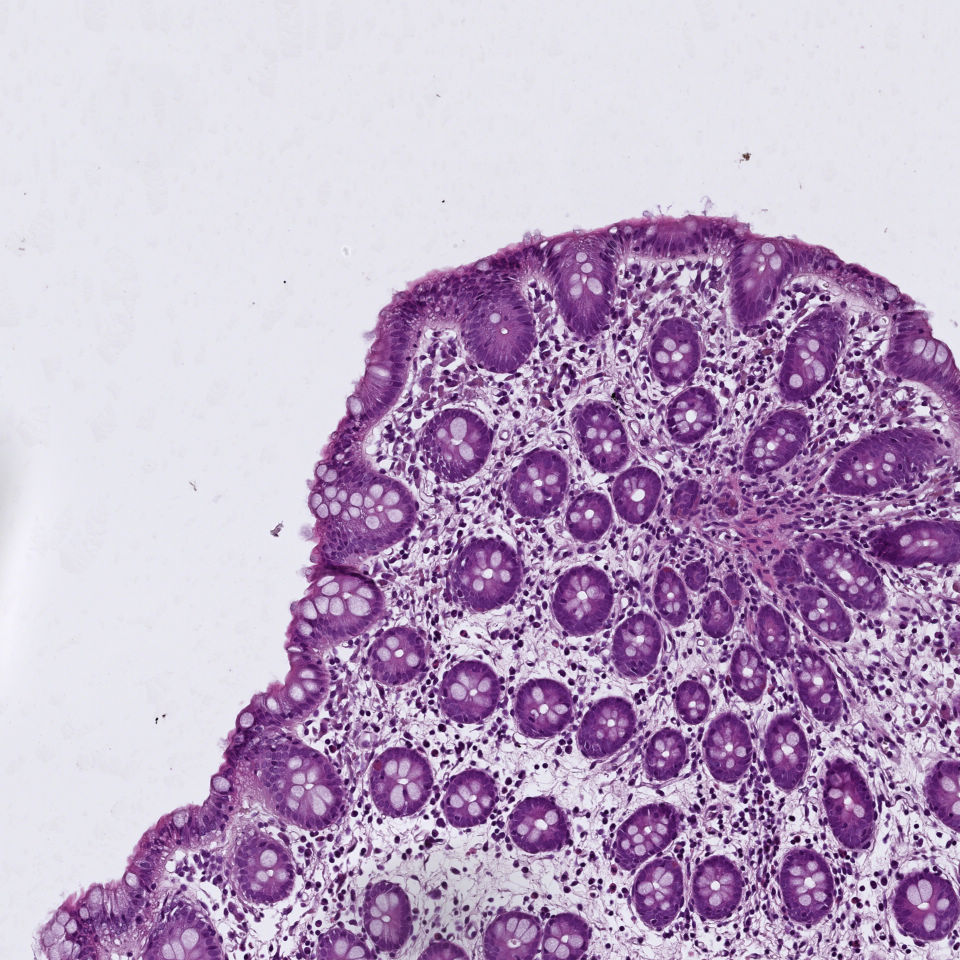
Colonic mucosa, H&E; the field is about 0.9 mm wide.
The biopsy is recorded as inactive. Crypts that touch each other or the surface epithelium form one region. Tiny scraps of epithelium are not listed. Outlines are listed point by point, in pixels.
Epithelium:
950,348 934,336 914,300 899,288 879,287 879,275 820,245 764,237 745,223 722,216 629,219 590,232 534,237 469,265 431,273 397,294 380,314 364,374 314,470 307,503 315,519 311,564 303,570 306,594 292,608 287,631 289,673 283,682 255,695 237,717 206,800 176,809 148,830 120,879 94,884 59,908 40,934 46,957 224,959 212,923 182,900 166,906 165,918 151,929 143,923 140,911 157,896 167,864 177,852 223,841 247,805 262,804 283,821 306,830 321,830 337,820 345,805 341,779 321,753 293,740 285,730 304,720 327,693 326,652 367,631 384,611 383,593 359,565 396,544 415,524 412,493 374,468 366,443 401,395 412,350 424,333 434,328 455,330 477,362 491,372 507,374 527,361 537,340 524,295 529,280 544,282 567,327 589,339 608,324 617,271 628,259 720,260 729,276 731,312 743,326 764,318 789,281 815,277 888,321 887,368 903,380 924,385 941,401 954,446 959,444 959,368
682,319 664,323 650,347 649,364 659,380 670,387 691,379 701,358 700,337 694,326
842,309 826,305 817,310 787,340 779,391 788,401 808,399 833,375 848,331 848,317
452,408 437,414 426,425 420,444 429,468 442,479 459,483 484,466 494,437 482,418 467,409
550,450 530,452 509,481 507,495 518,512 530,518 539,518 562,503 569,487 570,470 566,461
593,491 585,491 576,497 565,514 568,531 576,539 586,543 601,538 614,519 606,496
589,402 575,418 578,445 594,469 612,473 630,457 629,436 618,413 606,402
644,466 625,471 613,487 613,501 619,515 633,524 642,523 652,515 662,490 656,473
702,387 692,387 680,393 668,406 666,428 679,443 700,441 716,426 718,403 715,396
693,480 681,485 675,491 671,500 671,511 680,521 685,521 693,515 700,500 700,486
721,493 713,500 712,510 720,518 732,519 736,516 739,510 739,502 737,498 731,493
796,410 773,413 753,432 746,443 743,463 749,474 756,477 769,475 784,467 800,452 810,432 808,419
938,442 928,431 913,426 873,431 838,458 827,483 841,495 880,494 932,470 942,454
411,626 391,628 369,650 372,672 385,684 398,686 410,682 426,668 427,645 422,634
496,538 472,541 456,558 451,571 451,585 459,602 480,613 508,603 523,580 519,555
591,565 572,568 562,576 551,601 558,622 579,637 595,633 603,626 615,598 609,578
646,613 632,615 618,627 613,637 613,662 619,672 629,678 647,675 659,657 663,633 656,620
700,562 689,564 684,575 671,568 663,569 657,574 653,586 654,604 663,618 673,626 681,625 687,618 690,593 700,590 708,582 707,570
732,572 724,577 723,589 715,590 704,601 700,612 702,628 714,638 726,635 732,628 736,617 733,604 744,596 740,579
764,606 753,626 759,647 743,644 733,654 729,668 733,689 743,700 750,703 757,701 768,682 769,666 765,659 776,663 786,659 804,704 821,722 836,724 843,713 843,698 833,669 818,651 804,645 793,649 784,617 774,608
794,554 785,554 778,558 772,571 772,576 776,582 786,588 798,585 803,579 800,560
821,539 808,550 807,563 835,595 816,587 803,587 799,591 799,605 805,623 827,642 841,643 848,640 853,627 837,598 858,610 877,614 888,606 887,588 878,571 853,547 832,539
871,541 876,557 893,566 912,569 921,565 941,567 959,563 959,521 918,520 882,528
406,746 385,751 374,762 369,776 369,791 375,805 395,819 415,815 426,804 434,783 427,758
464,660 445,675 438,701 444,714 453,721 477,725 494,712 502,688 490,666 478,660
549,678 530,680 516,696 514,713 517,725 524,736 534,740 552,738 566,727 573,716 574,705 569,691 562,683
623,698 610,696 599,700 585,715 578,734 578,746 584,756 597,760 615,754 634,736 637,717 631,704
671,728 657,732 645,749 643,765 646,772 658,780 676,777 685,766 688,756 686,740 679,731
688,680 682,683 675,692 674,706 685,722 697,725 707,719 712,711 713,702 703,684
725,712 710,725 703,742 706,764 715,779 730,784 747,771 754,748 746,724 737,715
780,715 771,722 764,737 764,757 775,783 789,791 802,782 811,753 802,728 789,715
838,758 825,773 822,802 834,836 845,847 862,851 871,845 874,836 876,804 856,766
947,761 933,769 926,780 925,795 938,819 959,833 959,762
245,826 234,841 233,874 239,892 260,905 286,899 296,882 291,853 260,832 250,834
381,881 365,895 361,909 362,923 377,948 391,952 406,944 414,927 414,919 406,893 392,882
481,770 462,772 447,788 442,807 448,821 457,828 483,824 494,810 498,791 494,780
550,796 526,798 515,807 509,817 509,833 518,847 528,853 559,850 570,838 568,818
672,805 665,802 647,804 636,810 620,827 614,848 616,859 623,868 635,869 651,856 663,851 677,837 680,814
671,858 656,859 638,874 632,886 635,908 644,923 651,928 667,926 685,899 683,874
724,855 717,855 700,864 692,880 693,902 700,914 714,921 725,919 733,913 742,900 745,886 740,871
792,850 783,860 779,877 782,899 792,919 813,925 831,911 835,881 820,854 808,849
924,870 908,875 899,884 892,909 904,933 932,942 944,938 956,924 959,900 949,881
319,940 317,959 376,959 365,941 349,930 332,929
461,947 455,943 444,940 440,942 432,943 422,953 418,959 470,959
482,943 485,959 580,959 589,948 591,930 574,913 545,922 518,910 504,911 487,927
Epithelium makes up about 45% of the tissue, in 45 regions, 7 cut by the border.